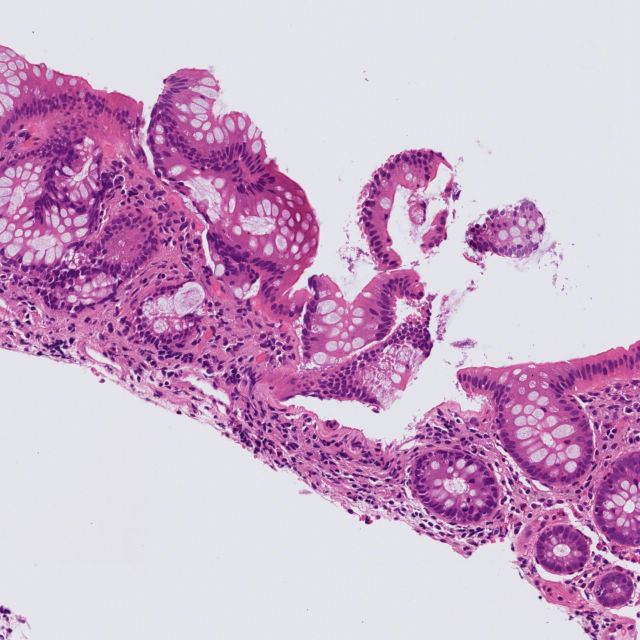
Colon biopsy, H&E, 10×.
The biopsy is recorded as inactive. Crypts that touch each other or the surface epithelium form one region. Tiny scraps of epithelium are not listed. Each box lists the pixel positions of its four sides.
Epithelium:
left=0, top=45, right=443, bottom=407
left=420, top=210, right=449, bottom=254
left=468, top=198, right=546, bottom=261
left=130, top=279, right=205, bottom=352
left=456, top=339, right=639, bottom=484
left=409, top=448, right=501, bottom=525
left=594, top=451, right=639, bottom=547
left=534, top=525, right=590, bottom=576
left=588, top=571, right=635, bottom=609
Epithelium makes up about 55% of the tissue, in 9 regions, 3 cut by the border.